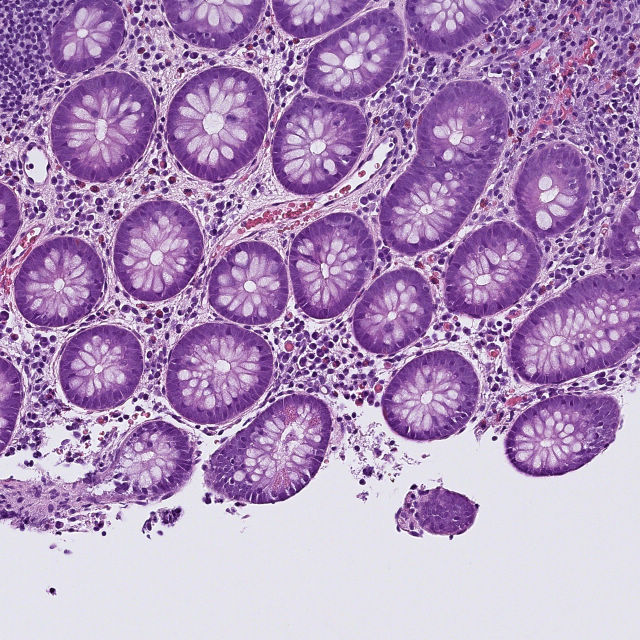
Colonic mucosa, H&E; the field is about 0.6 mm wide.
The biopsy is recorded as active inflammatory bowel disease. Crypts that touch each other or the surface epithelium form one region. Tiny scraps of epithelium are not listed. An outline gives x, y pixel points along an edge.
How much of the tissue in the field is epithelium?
About 55%.
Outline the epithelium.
(125, 73) (82, 81) (56, 110) (52, 150) (79, 179) (104, 183) (120, 177) (151, 140) (157, 119) (153, 98) (142, 82)
(112, 2) (83, 0) (59, 22) (50, 39) (50, 55) (57, 69) (75, 74) (103, 64) (117, 53) (126, 24)
(162, 0) (175, 31) (192, 45) (213, 51) (230, 48) (245, 39) (257, 26) (266, 2)
(230, 66) (194, 76) (177, 92) (166, 117) (171, 151) (191, 174) (210, 183) (225, 180) (247, 165) (269, 126) (269, 105) (253, 74)
(272, 0) (279, 25) (292, 36) (307, 39) (339, 28) (313, 48) (305, 81) (319, 97) (292, 103) (271, 148) (274, 173) (285, 189) (323, 195) (353, 169) (368, 136) (361, 112) (345, 102) (375, 93) (392, 77) (406, 50) (404, 29) (386, 9) (341, 27) (371, 0)
(483, 81) (450, 84) (418, 121) (416, 153) (380, 206) (381, 234) (402, 254) (423, 253) (453, 237) (498, 164) (509, 110)
(405, 18) (421, 47) (443, 54) (477, 38) (514, 0) (407, 0)
(0, 183) (0, 257) (9, 248) (22, 223) (18, 199)
(80, 239) (48, 240) (27, 257) (14, 282) (15, 302) (21, 314) (35, 325) (44, 328) (70, 325) (87, 315) (102, 296) (106, 278) (101, 260)
(164, 198) (145, 202) (127, 216) (116, 235) (113, 252) (116, 275) (123, 287) (148, 303) (169, 300) (185, 288) (205, 250) (194, 216) (179, 203)
(371, 233) (352, 213) (330, 214) (295, 238) (288, 267) (268, 244) (238, 243) (224, 253) (210, 274) (208, 300) (221, 315) (251, 326) (279, 318) (291, 291) (298, 306) (313, 318) (336, 317) (353, 302) (373, 267) (376, 250)
(516, 226) (492, 223) (470, 234) (459, 246) (444, 277) (444, 296) (450, 309) (474, 318) (492, 316) (515, 304) (531, 288) (540, 273) (542, 256) (536, 244)
(639, 177) (606, 242) (608, 257) (631, 268) (575, 283) (522, 323) (507, 362) (527, 382) (550, 386) (613, 367) (639, 346)
(566, 144) (552, 144) (530, 156) (513, 186) (519, 221) (543, 239) (561, 234) (581, 217) (591, 190) (584, 158)
(0, 357) (0, 455) (11, 440) (25, 396) (22, 375)
(115, 325) (82, 331) (62, 353) (59, 380) (66, 397) (92, 412) (121, 405) (141, 381) (141, 345) (131, 332)
(205, 323) (190, 330) (171, 352) (167, 398) (188, 420) (218, 425) (248, 411) (263, 396) (273, 377) (274, 358) (252, 332)
(411, 268) (385, 274) (366, 291) (355, 308) (352, 330) (367, 351) (395, 354) (430, 327) (435, 310) (426, 279)
(458, 352) (429, 352) (392, 379) (381, 408) (393, 432) (424, 443) (447, 439) (469, 422) (481, 385) (472, 364)
(187, 435) (163, 420) (140, 425) (120, 444) (107, 469) (86, 474) (82, 498) (90, 506) (171, 496) (187, 483) (195, 467)
(327, 404) (302, 393) (272, 404) (212, 456) (208, 486) (233, 501) (255, 505) (295, 496) (315, 477) (331, 443) (333, 416)
(433, 491) (421, 504) (419, 521) (431, 533) (444, 536) (464, 532) (474, 522) (474, 504) (460, 493) (446, 489)
(617, 402) (606, 395) (572, 394) (539, 402) (516, 420) (507, 434) (505, 453) (518, 471) (530, 477) (557, 477) (580, 469) (615, 440) (621, 418)